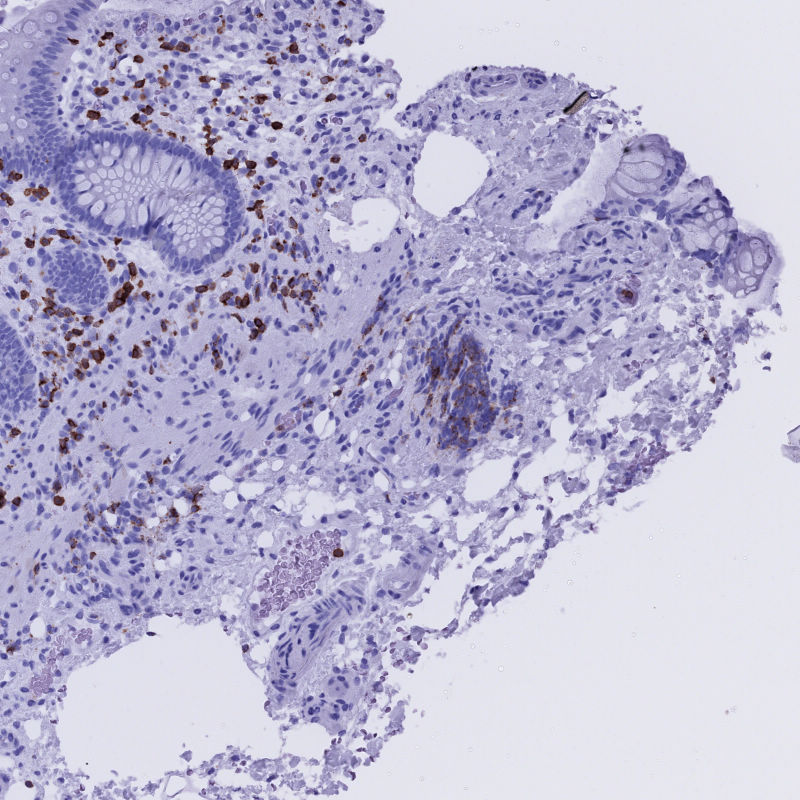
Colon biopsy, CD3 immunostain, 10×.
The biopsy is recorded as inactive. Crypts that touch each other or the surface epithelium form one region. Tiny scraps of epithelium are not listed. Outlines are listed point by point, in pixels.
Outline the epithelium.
0,32 0,176 47,188 78,224 149,246 180,277 205,275 245,225 240,182 175,138 64,127 57,107 66,63 106,0 49,0
41,255 39,277 65,303 77,309 99,309 109,298 110,279 99,258 71,248 54,249
626,143 603,183 598,205 590,211 592,217 637,220 652,215 667,226 680,258 703,267 710,290 721,289 733,297 760,290 778,258 774,242 763,232 741,228 731,202 711,177 695,177 684,184 688,161 666,138 648,133
0,310 0,408 20,417 36,405 38,368 17,328
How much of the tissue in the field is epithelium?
About 10%.